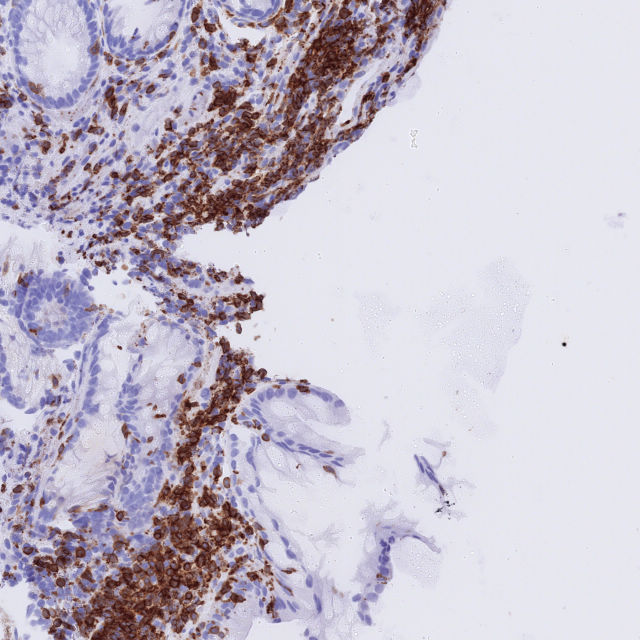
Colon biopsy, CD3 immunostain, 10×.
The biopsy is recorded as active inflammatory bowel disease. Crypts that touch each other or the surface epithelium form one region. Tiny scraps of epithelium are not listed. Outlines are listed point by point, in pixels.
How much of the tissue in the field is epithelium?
About 30%.
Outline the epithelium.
(17, 81) (47, 109) (76, 106) (100, 77) (103, 36) (125, 59) (145, 59) (177, 36) (190, 0) (146, 0) (147, 6) (160, 4) (169, 18) (160, 33) (136, 27) (130, 34) (123, 33) (125, 16) (110, 5) (112, 0) (101, 0) (102, 26) (90, 0) (14, 0) (9, 21); excluding (40, 0) (45, 1) (45, 6) (48, 9) (60, 6) (72, 13) (77, 21) (77, 31) (72, 36) (82, 45) (82, 65) (55, 85) (38, 66) (35, 68) (34, 76) (29, 73) (33, 53) (28, 48) (39, 44) (45, 45) (48, 42) (47, 32) (54, 35) (59, 26) (66, 24) (67, 16) (62, 13) (57, 20) (48, 22) (46, 14) (39, 13) (36, 8) (36, 4)
(215, 0) (230, 13) (256, 22) (272, 18) (279, 12) (284, 0)
(61, 271) (23, 273) (10, 290) (0, 284) (0, 398) (28, 414) (58, 404) (66, 376) (41, 361) (77, 343) (97, 312) (85, 284); excluding (3, 310) (15, 320) (15, 325) (19, 329) (19, 332) (31, 343) (27, 356) (17, 364) (13, 362) (8, 354) (8, 349) (5, 345) (5, 337) (0, 328) (2, 323) (0, 313)
(184, 324) (146, 312) (136, 326) (117, 310) (88, 338) (86, 389) (43, 483) (37, 538) (108, 508) (130, 531) (152, 522) (179, 416) (206, 362) (204, 340); excluding (113, 424) (119, 438) (119, 447) (105, 448) (101, 460) (86, 469) (81, 457) (85, 451) (83, 446) (85, 435) (91, 431) (95, 431) (99, 426); excluding (113, 330) (116, 332) (115, 338) (117, 340) (116, 344) (111, 342) (113, 347) (119, 350) (124, 348) (130, 355) (130, 360) (128, 363) (127, 376) (121, 381) (117, 377) (116, 366) (110, 371) (107, 371) (101, 365) (101, 362) (104, 359) (111, 359) (111, 356) (109, 354) (105, 353) (103, 348) (100, 345) (100, 342) (107, 337) (111, 336)
(306, 382) (265, 387) (244, 403) (232, 417) (231, 427) (251, 431) (248, 445) (230, 430) (227, 434) (228, 462) (237, 477) (240, 504) (253, 519) (268, 517) (276, 531) (281, 525) (263, 498) (262, 491) (271, 489) (263, 483) (262, 469) (270, 466) (280, 479) (300, 484) (311, 469) (339, 480) (340, 470) (353, 460) (338, 449) (335, 440) (311, 426) (313, 421) (333, 426) (349, 423) (350, 411) (345, 402)
(423, 537) (401, 518) (371, 520) (367, 530) (373, 547) (365, 553) (354, 576) (360, 590) (349, 594) (341, 591) (332, 578) (320, 574) (321, 563) (310, 569) (300, 548) (284, 536) (281, 539) (285, 554) (294, 564) (276, 564) (268, 579) (248, 575) (227, 580) (206, 618) (187, 639) (245, 639) (256, 618) (271, 624) (301, 620) (308, 624) (306, 639) (328, 639) (328, 630) (335, 627) (353, 603) (354, 621) (373, 626) (371, 605) (378, 602) (393, 578) (392, 554) (407, 539) (421, 542)